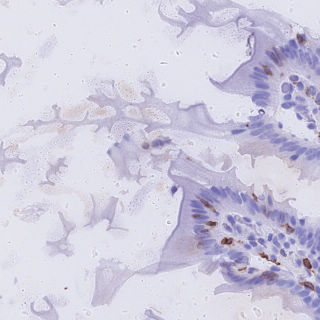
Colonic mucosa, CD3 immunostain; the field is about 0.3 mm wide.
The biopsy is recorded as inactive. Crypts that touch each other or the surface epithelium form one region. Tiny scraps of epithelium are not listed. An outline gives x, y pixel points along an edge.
Epithelium:
88,97 102,108 113,108 115,122 139,127 136,132 124,131 106,151 118,177 130,179 132,165 148,155 155,170 166,168 172,189 181,194 176,225 161,249 154,274 197,264 205,275 217,271 224,282 215,288 216,295 246,294 253,301 277,297 284,311 319,319 319,290 275,268 261,270 252,265 251,255 221,229 226,213 249,216 281,230 319,257 319,217 303,216 290,204 290,197 277,200 267,185 259,190 243,182 228,156 214,170 187,153 176,140 182,134 234,141 241,156 253,160 275,157 301,181 319,180 319,144 286,131 275,118 280,83 288,74 301,74 304,80 319,85 319,35 314,36 306,27 301,31 284,30 261,10 244,13 249,24 248,58 213,85 221,92 250,99 257,113 246,121 226,118 217,122 203,101 186,106 179,100 167,103 156,96 156,84 146,76 139,80 142,100 123,102 118,95 110,97 99,91
Epithelium makes up about 60% of the tissue, in 1 region, 1 cut by the border.